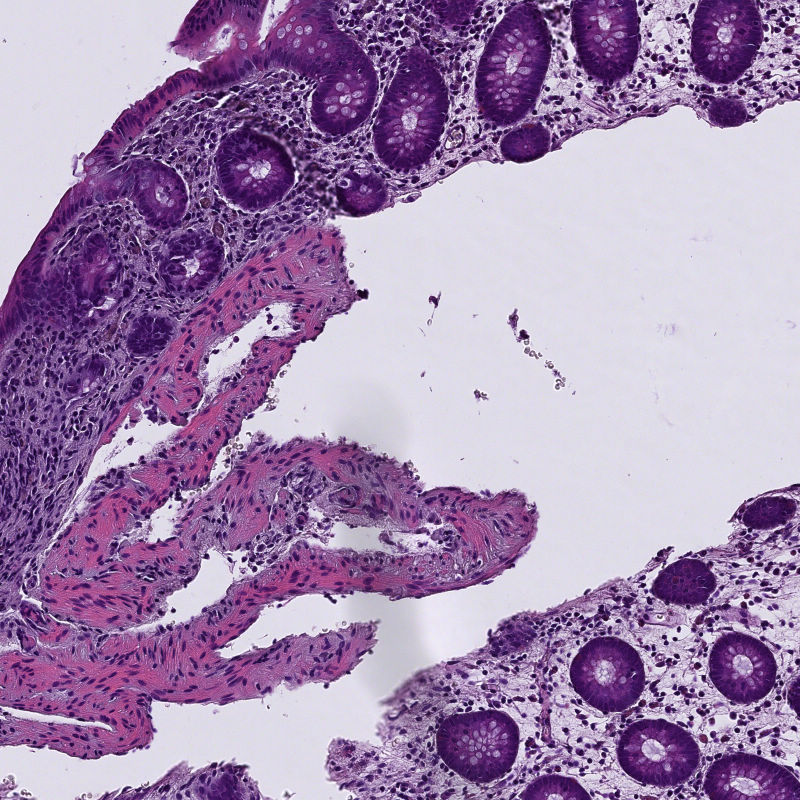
Colonic mucosa, H&E; the field is about 0.7 mm wide.
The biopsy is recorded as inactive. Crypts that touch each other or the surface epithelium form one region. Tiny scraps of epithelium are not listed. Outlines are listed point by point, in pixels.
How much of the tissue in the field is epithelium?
About 25%.
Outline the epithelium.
343,0 287,0 281,10 274,9 276,0 197,2 173,45 198,67 177,72 160,85 159,96 147,96 122,113 85,158 82,179 60,200 21,262 0,308 0,372 5,350 27,325 89,328 131,296 135,283 101,233 68,263 45,270 54,244 78,216 129,199 151,227 165,231 179,225 189,198 181,177 156,161 123,161 126,147 175,102 289,70 322,79 311,108 320,130 341,136 365,121 379,82 371,60 338,28
420,50 403,58 373,129 378,156 397,171 416,170 428,162 449,115 444,80 435,61
431,0 435,13 442,21 449,25 457,25 466,21 478,0
530,4 511,11 496,27 476,73 478,108 502,127 521,120 535,106 551,61 550,31 540,10
547,130 539,125 522,126 503,139 501,143 502,154 506,159 518,164 525,164 543,157 548,151 551,141
574,0 572,37 583,68 606,84 622,80 633,70 642,40 634,0
753,0 703,0 692,25 691,57 709,81 733,82 752,65 764,37
707,107 710,119 723,126 737,125 748,115 745,106 733,98 718,98
203,231 180,235 169,245 159,268 166,289 184,299 205,291 224,265 221,244
242,128 231,134 216,154 218,181 232,202 246,210 259,211 280,200 294,182 294,167 283,146 265,135
336,188 339,205 351,216 365,217 380,211 387,201 384,183 372,174 350,173
109,364 94,356 79,365 71,373 70,395 74,398 87,398 101,390 110,382 113,374
163,315 142,315 132,325 127,338 127,347 132,353 140,357 154,358 161,356 173,343 176,327
796,506 786,497 768,496 758,499 744,510 743,522 748,527 762,531 781,529 792,518
541,618 536,614 524,614 507,620 491,641 494,653 506,656 527,648 537,635
599,637 580,650 570,668 570,678 586,703 613,713 637,701 647,677 643,661 632,646 614,637
659,574 652,586 655,597 661,601 681,606 697,606 704,603 714,591 717,583 706,564 695,559 683,559 675,562
729,633 722,636 711,650 709,675 725,697 747,705 769,693 775,683 778,666 763,643 747,634
502,711 454,714 439,728 436,744 440,756 473,783 502,777 517,758 521,735 513,719
621,735 617,759 626,773 644,785 665,788 680,784 699,765 700,752 694,739 664,719 636,722
704,784 710,799 799,799 799,781 788,768 750,753 717,761
207,792 207,799 247,799 246,790 240,779 232,772 226,772 214,781
523,794 523,799 591,799 576,780 562,775 545,775 538,778 528,786